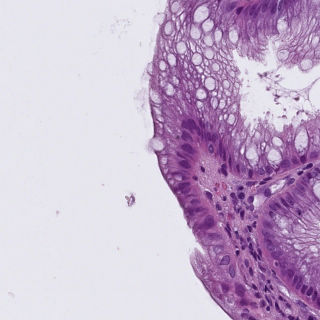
Colonic mucosa, H&E; the field is about 0.3 mm wide.
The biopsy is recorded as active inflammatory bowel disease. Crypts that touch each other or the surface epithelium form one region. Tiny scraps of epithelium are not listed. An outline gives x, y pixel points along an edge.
Epithelium makes up about 75% of the tissue, in 2 regions, 2 cut by the border.
Epithelium:
(168, 0) (147, 100) (158, 167) (200, 246) (192, 252) (192, 271) (232, 319) (274, 319) (236, 271) (220, 218) (202, 194) (200, 170) (210, 159) (236, 177) (258, 180) (319, 159) (319, 115) (281, 130) (246, 121) (235, 50) (258, 61) (272, 40) (289, 38) (279, 49) (287, 65) (318, 64) (319, 0)
(318, 165) (263, 205) (258, 238) (283, 285) (319, 310)